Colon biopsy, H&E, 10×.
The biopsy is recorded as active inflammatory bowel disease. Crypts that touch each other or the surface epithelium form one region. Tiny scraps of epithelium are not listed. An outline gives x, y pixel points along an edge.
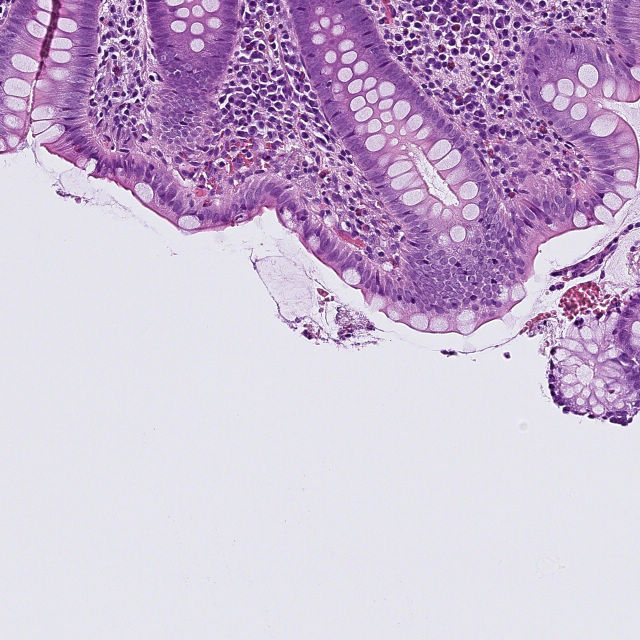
Epithelium makes up about 55% of the tissue, in 3 regions, 3 cut by the border.
Epithelium:
0,30 0,155 22,151 33,111 49,108 59,133 45,146 84,171 93,163 90,176 128,190 184,232 218,231 273,210 367,306 380,301 379,312 422,333 466,335 501,319 527,294 539,247 615,216 639,177 635,132 603,105 639,101 639,0 611,0 608,48 553,34 527,54 531,102 584,152 591,174 576,188 542,181 504,207 468,139 391,57 359,0 285,0 322,110 403,229 398,271 368,262 278,179 196,201 164,166 108,152 88,119 103,0 16,0; excluding 421,154 436,170 437,174 458,201 456,204 446,205 439,197 430,192 429,187 417,166 417,161; excluding 16,57 27,57 37,63 30,108 15,109 9,104 10,95 7,91 7,82 24,80 26,76 24,71 16,66
240,0 145,0 159,71 149,110 161,146 182,157 205,136 236,44
639,292 621,311 573,326 548,356 550,392 566,412 620,425 639,412